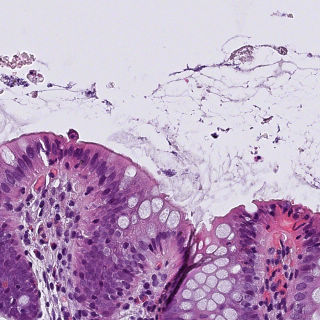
Colon biopsy, H&E, 10×.
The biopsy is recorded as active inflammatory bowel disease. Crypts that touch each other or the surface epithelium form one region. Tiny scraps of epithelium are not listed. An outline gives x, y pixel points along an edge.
Epithelium makes up about 60% of the tissue, in 1 region, 1 cut by the border.
Epithelium:
0,145 0,313 7,318 37,319 39,285 9,207 38,176 58,169 78,184 85,208 73,272 73,302 82,319 117,319 122,301 163,258 173,275 160,319 262,319 259,265 274,232 287,233 294,245 286,318 319,319 317,211 259,199 253,211 241,205 198,227 146,169 81,140 72,128